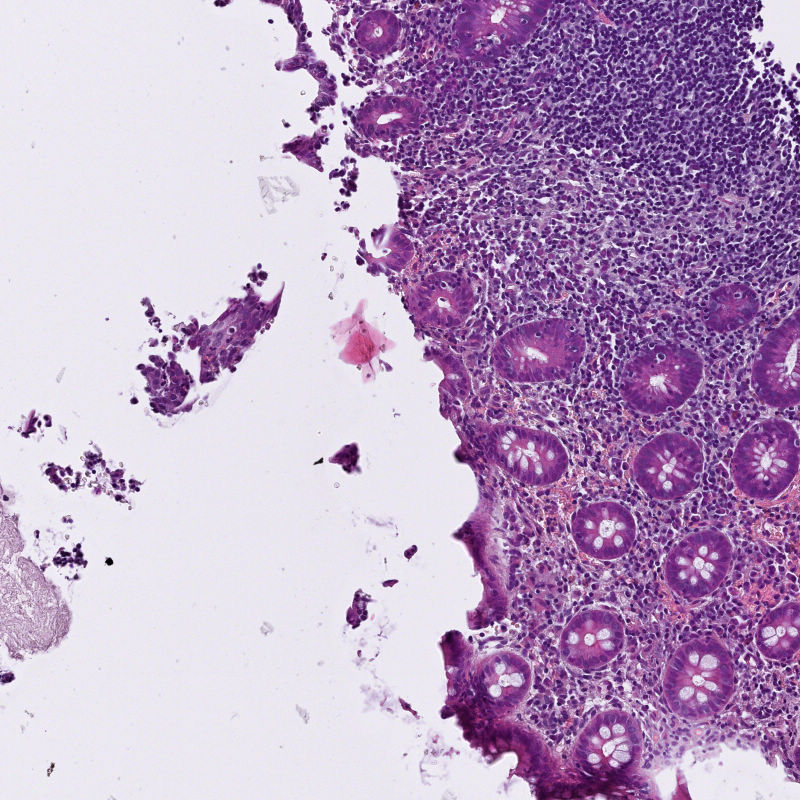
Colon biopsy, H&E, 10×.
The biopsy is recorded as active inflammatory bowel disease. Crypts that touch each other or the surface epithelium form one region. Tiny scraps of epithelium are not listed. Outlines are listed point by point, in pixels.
Epithelium:
(260, 0) (265, 4) (281, 8) (288, 22) (297, 33) (295, 55) (285, 61) (278, 61) (274, 66) (277, 71) (289, 73) (304, 69) (317, 82) (318, 94) (306, 110) (311, 120) (317, 122) (321, 117) (321, 112) (326, 107) (336, 104) (338, 85) (335, 76) (329, 72) (328, 65) (316, 59) (313, 49) (307, 42) (312, 33) (304, 22) (300, 0)
(421, 105) (407, 97) (379, 97) (358, 111) (356, 128) (370, 139) (395, 140) (421, 124)
(373, 10) (359, 23) (356, 37) (366, 50) (375, 55) (381, 55) (396, 45) (401, 25) (397, 17) (388, 10)
(460, 51) (478, 63) (491, 64) (528, 40) (553, 0) (464, 0) (455, 25)
(283, 147) (285, 152) (291, 153) (298, 159) (304, 161) (317, 170) (321, 171) (323, 169) (323, 164) (318, 156) (318, 151) (328, 142) (324, 135) (315, 134) (311, 138) (300, 136) (287, 143)
(381, 225) (375, 228) (372, 237) (383, 254) (378, 257) (369, 254) (366, 261) (374, 273) (389, 276) (407, 266) (413, 256) (414, 248) (401, 230)
(439, 272) (424, 280) (408, 296) (407, 309) (423, 324) (451, 329) (467, 319) (476, 301) (475, 293) (462, 275)
(424, 351) (426, 361) (433, 362) (443, 375) (438, 385) (441, 412) (460, 428) (460, 444) (454, 452) (459, 461) (468, 463) (482, 475) (498, 467) (534, 487) (549, 485) (563, 476) (569, 459) (555, 436) (521, 425) (490, 424) (465, 416) (464, 406) (472, 386) (464, 365) (445, 350)
(582, 337) (562, 319) (533, 322) (500, 339) (493, 361) (498, 373) (515, 383) (559, 380) (579, 366) (585, 350)
(695, 352) (677, 344) (644, 350) (621, 376) (623, 396) (648, 414) (680, 406) (694, 393) (703, 374)
(748, 285) (736, 282) (715, 290) (702, 311) (704, 323) (718, 332) (729, 332) (748, 325) (760, 306) (756, 293)
(799, 311) (770, 333) (753, 366) (758, 397) (779, 409) (799, 403)
(491, 485) (482, 489) (478, 506) (459, 532) (473, 559) (474, 572) (480, 577) (483, 588) (477, 607) (468, 615) (470, 626) (478, 630) (500, 622) (507, 613) (509, 603) (493, 565) (492, 535) (496, 491)
(583, 508) (572, 522) (572, 534) (579, 549) (598, 559) (622, 556) (633, 546) (636, 528) (627, 508) (615, 502) (599, 502)
(665, 433) (640, 451) (634, 461) (634, 475) (639, 485) (652, 496) (676, 499) (696, 487) (704, 460) (692, 440) (676, 433)
(779, 419) (763, 422) (747, 433) (732, 460) (738, 488) (762, 501) (775, 498) (799, 469) (798, 437) (791, 425)
(445, 635) (447, 704) (442, 716) (456, 717) (464, 737) (483, 755) (498, 760) (513, 753) (516, 773) (538, 799) (660, 799) (641, 770) (643, 735) (632, 716) (619, 710) (601, 713) (561, 765) (534, 732) (505, 720) (529, 691) (527, 663) (508, 651) (476, 660) (458, 631)
(605, 610) (579, 614) (564, 630) (560, 652) (566, 662) (590, 670) (606, 664) (621, 650) (623, 625) (614, 614)
(711, 639) (695, 640) (682, 646) (671, 657) (664, 672) (664, 694) (669, 706) (676, 714) (694, 721) (717, 714) (735, 688) (730, 655) (723, 645)
(723, 535) (703, 531) (684, 539) (671, 552) (665, 563) (665, 576) (675, 591) (687, 598) (709, 595) (722, 583) (733, 552)
(797, 603) (787, 603) (769, 612) (758, 625) (756, 642) (766, 657) (786, 661) (799, 650)
Epithelium makes up about 25% of the tissue, in 21 regions, 6 cut by the border.